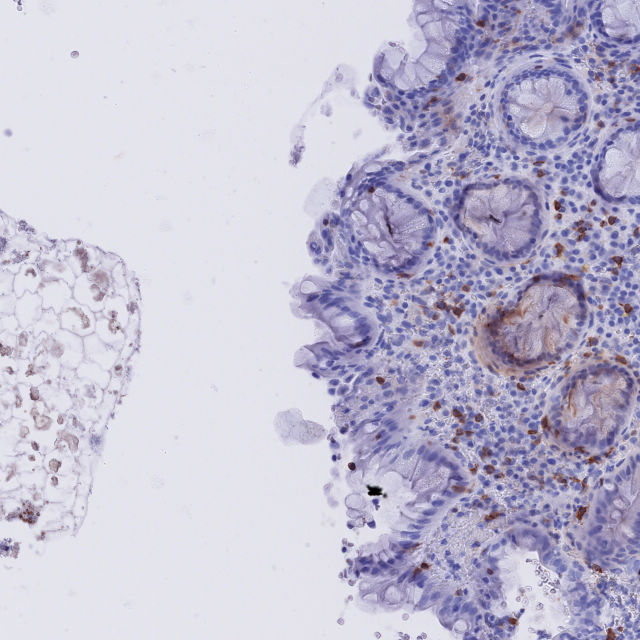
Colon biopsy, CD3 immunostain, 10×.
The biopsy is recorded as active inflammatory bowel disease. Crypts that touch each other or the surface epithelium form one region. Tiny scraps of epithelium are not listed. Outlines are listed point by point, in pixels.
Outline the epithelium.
(414, 0) (412, 20) (421, 32) (423, 50) (417, 55) (398, 46) (380, 51) (372, 83) (362, 93) (368, 113) (396, 133) (392, 147) (402, 156) (351, 164) (336, 209) (317, 222) (306, 242) (320, 273) (306, 276) (291, 292) (297, 309) (323, 330) (299, 351) (296, 363) (325, 379) (329, 393) (342, 405) (339, 414) (352, 445) (354, 470) (378, 479) (393, 474) (397, 490) (409, 495) (390, 530) (362, 546) (346, 571) (370, 605) (429, 611) (461, 639) (515, 639) (518, 617) (500, 612) (512, 588) (511, 564) (517, 554) (535, 554) (563, 583) (571, 611) (549, 639) (607, 639) (582, 572) (537, 529) (516, 527) (495, 536) (467, 584) (451, 585) (418, 563) (431, 530) (466, 491) (468, 480) (452, 454) (413, 435) (412, 410) (424, 379) (408, 363) (379, 362) (369, 349) (376, 327) (360, 305) (364, 285) (373, 272) (403, 276) (417, 270) (436, 243) (434, 212) (399, 176) (448, 149) (452, 132) (441, 97) (458, 81) (477, 39) (512, 35) (530, 3) (541, 22) (556, 31) (565, 23) (568, 0)
(526, 67) (514, 72) (498, 93) (501, 124) (520, 147) (556, 150) (573, 139) (586, 122) (589, 94) (579, 77) (554, 65)
(576, 0) (582, 1) (589, 10) (594, 27) (603, 38) (620, 45) (639, 44) (639, 0)
(639, 119) (607, 137) (591, 168) (593, 189) (609, 204) (639, 207)
(467, 184) (455, 196) (450, 209) (453, 223) (482, 254) (502, 263) (513, 263) (530, 254) (546, 221) (543, 200) (534, 185) (516, 176)
(581, 284) (560, 272) (529, 280) (486, 317) (479, 338) (484, 359) (495, 368) (519, 370) (556, 362) (572, 351) (588, 319)
(628, 370) (602, 362) (576, 371) (550, 397) (548, 427) (553, 440) (578, 451) (610, 447) (628, 421) (635, 381)
(639, 453) (605, 481) (594, 503) (584, 560) (597, 569) (627, 564) (639, 549)
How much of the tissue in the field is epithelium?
About 45%.